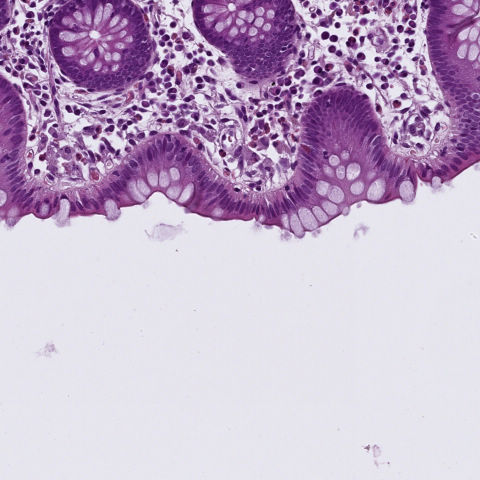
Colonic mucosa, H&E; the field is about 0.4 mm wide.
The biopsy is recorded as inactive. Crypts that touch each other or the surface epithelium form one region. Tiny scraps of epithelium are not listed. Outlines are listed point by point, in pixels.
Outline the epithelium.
479,0 427,0 428,54 448,108 439,144 424,156 398,153 365,95 331,89 304,111 292,176 263,193 240,191 173,133 151,137 81,187 52,188 27,164 27,114 0,73 0,220 113,218 160,193 192,214 303,237 358,203 405,202 419,186 437,189 479,162
65,4 49,27 51,53 65,75 78,86 99,93 130,86 151,64 154,43 143,12 133,2 72,0
192,1 200,33 249,81 272,79 296,52 299,26 291,0
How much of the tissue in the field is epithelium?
About 50%.